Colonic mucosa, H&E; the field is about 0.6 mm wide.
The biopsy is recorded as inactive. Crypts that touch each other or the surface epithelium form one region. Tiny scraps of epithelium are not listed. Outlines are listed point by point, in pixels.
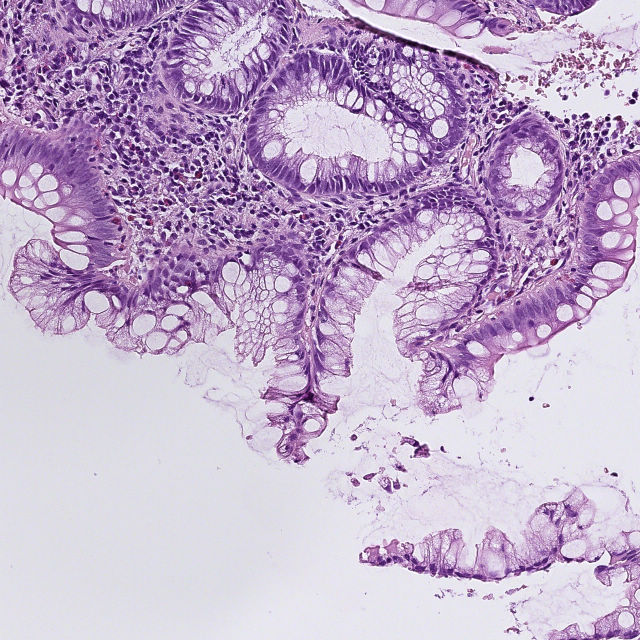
Epithelium:
(0, 113) (0, 195) (39, 211) (53, 226) (51, 241) (34, 235) (14, 253) (7, 282) (13, 299) (43, 331) (65, 336) (93, 322) (115, 348) (141, 358) (163, 355) (172, 341) (183, 349) (229, 330) (244, 361) (261, 346) (270, 348) (274, 365) (263, 390) (268, 403) (282, 407) (267, 420) (281, 431) (275, 446) (284, 459) (305, 460) (307, 440) (319, 437) (328, 415) (340, 410) (340, 395) (321, 386) (351, 375) (356, 316) (385, 279) (376, 263) (393, 271) (414, 242) (459, 225) (455, 243) (421, 261) (396, 293) (403, 303) (394, 311) (395, 341) (403, 357) (422, 363) (416, 404) (434, 417) (462, 407) (456, 380) (473, 380) (481, 402) (504, 355) (545, 344) (590, 316) (597, 294) (609, 296) (624, 281) (603, 278) (596, 268) (613, 263) (629, 269) (636, 257) (639, 154) (608, 168) (589, 190) (571, 267) (472, 329) (451, 334) (492, 280) (499, 254) (481, 204) (457, 180) (418, 196) (334, 265) (311, 345) (316, 374) (307, 377) (306, 360) (296, 352) (310, 276) (296, 245) (275, 241) (231, 254) (174, 254) (141, 285) (120, 283) (109, 267) (122, 222) (94, 160) (95, 128) (77, 121) (53, 136)
(58, 1) (68, 17) (80, 27) (121, 32) (148, 24) (162, 13) (191, 0)
(163, 63) (177, 98) (212, 113) (236, 111) (259, 91) (247, 153) (269, 179) (314, 199) (405, 188) (440, 166) (467, 127) (463, 95) (437, 52) (406, 38) (310, 43) (261, 90) (292, 34) (286, 0) (201, 0); excluding (282, 108) (299, 99) (327, 97) (352, 113) (379, 121) (392, 136) (398, 136) (402, 161) (397, 163) (389, 157) (377, 162) (371, 177) (370, 164) (360, 156) (349, 155) (344, 166) (339, 157) (318, 157) (308, 180) (301, 168) (312, 155) (301, 150) (289, 155) (286, 151) (289, 142) (279, 130); excluding (267, 20) (266, 32) (236, 68) (211, 76) (203, 70) (210, 52) (229, 32) (255, 17)
(381, 10) (392, 17) (436, 25) (457, 38) (463, 27) (478, 24) (479, 35) (486, 30) (500, 38) (508, 36) (514, 28) (510, 21) (492, 15) (476, 0) (383, 0)
(536, 116) (521, 118) (505, 131) (489, 164) (487, 186) (493, 202) (519, 221) (543, 217) (564, 185) (560, 145); excluding (519, 147) (537, 155) (541, 159) (546, 169) (544, 173) (548, 178) (543, 186) (524, 189) (509, 183) (512, 177) (510, 160) (518, 154) (517, 149)
(525, 0) (534, 7) (560, 16) (577, 15) (599, 0)
(639, 639) (639, 530) (622, 531) (617, 538) (593, 546) (586, 530) (593, 523) (596, 510) (577, 487) (563, 500) (545, 502) (535, 510) (527, 523) (529, 530) (523, 534) (525, 545) (520, 552) (503, 532) (491, 527) (476, 548) (471, 567) (460, 565) (465, 544) (456, 528) (426, 537) (420, 544) (420, 557) (416, 556) (415, 544) (396, 538) (381, 546) (367, 546) (359, 555) (362, 564) (376, 567) (398, 564) (438, 578) (499, 582) (523, 572) (546, 572) (556, 561) (594, 563) (607, 552) (609, 563) (598, 565) (594, 574) (603, 585) (610, 586) (613, 577) (625, 573) (628, 604) (595, 621) (591, 633) (568, 627) (546, 639)
Epithelium makes up about 55% of the tissue, in 7 regions, 6 cut by the border.